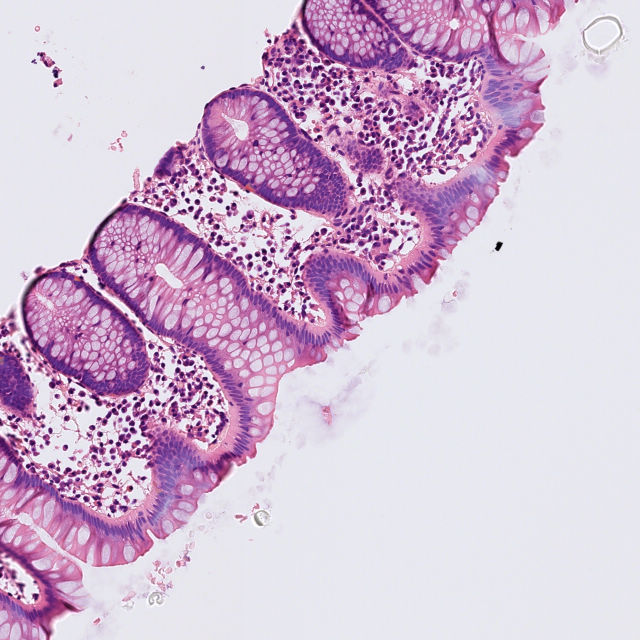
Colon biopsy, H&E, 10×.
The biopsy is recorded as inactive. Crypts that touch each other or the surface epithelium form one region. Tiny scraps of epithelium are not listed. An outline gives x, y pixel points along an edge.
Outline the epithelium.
(568, 0) (303, 0) (299, 17) (311, 43) (347, 67) (402, 69) (411, 59) (402, 43) (449, 63) (480, 61) (479, 92) (497, 129) (490, 146) (455, 177) (396, 185) (402, 207) (422, 224) (421, 242) (398, 264) (378, 271) (353, 255) (326, 250) (306, 262) (302, 279) (323, 312) (319, 324) (290, 317) (164, 213) (124, 204) (100, 224) (87, 248) (90, 266) (150, 331) (202, 358) (228, 401) (230, 428) (210, 451) (173, 429) (148, 432) (151, 491) (118, 518) (65, 497) (29, 472) (0, 434) (0, 552) (39, 590) (37, 601) (23, 603) (0, 589) (0, 639) (50, 639) (54, 620) (75, 609) (82, 585) (72, 556) (98, 568) (121, 566) (144, 555) (154, 538) (180, 529) (234, 465) (256, 454) (273, 426) (285, 373) (325, 361) (356, 338) (361, 321) (388, 313) (414, 296) (419, 283) (435, 278) (440, 261) (481, 223) (510, 168) (505, 157) (517, 157) (542, 123) (543, 80) (528, 70) (543, 54) (512, 60) (505, 47) (520, 51) (529, 33) (541, 31) (542, 15) (555, 24); excluding (16, 517) (20, 514) (29, 514) (31, 516) (34, 524) (42, 528) (67, 553) (67, 555) (66, 556) (62, 555) (54, 549) (49, 547) (36, 536) (36, 533) (34, 530) (28, 525) (21, 523)
(206, 105) (201, 135) (219, 173) (288, 210) (326, 219) (346, 215) (352, 190) (345, 175) (302, 135) (277, 100) (258, 89) (235, 87)
(174, 147) (170, 147) (163, 159) (153, 170) (154, 176) (169, 177) (175, 171) (177, 167) (176, 150)
(341, 144) (341, 150) (362, 169) (377, 172) (382, 168) (382, 156) (378, 150) (362, 146) (354, 141) (346, 141)
(1, 351) (0, 403) (11, 412) (25, 413) (36, 396) (31, 380) (18, 358) (8, 351)
(38, 276) (21, 301) (32, 349) (55, 371) (98, 395) (118, 398) (139, 391) (151, 363) (137, 327) (79, 276) (66, 270)
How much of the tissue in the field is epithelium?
About 55%.